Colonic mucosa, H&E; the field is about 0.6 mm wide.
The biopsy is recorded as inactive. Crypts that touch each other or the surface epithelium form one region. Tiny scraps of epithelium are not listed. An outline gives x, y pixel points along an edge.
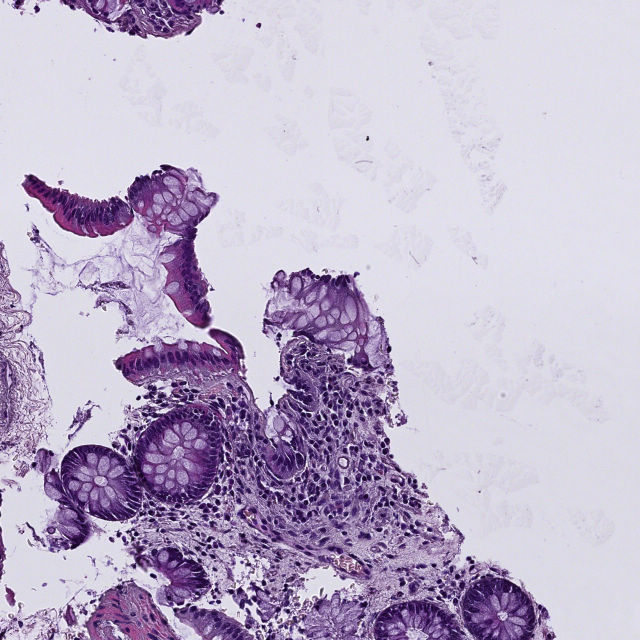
Epithelium makes up about 35% of the tissue, in 9 regions, 5 cut by the border.
Epithelium:
(68, 0) (71, 4) (79, 9) (92, 15) (95, 18) (107, 23) (115, 21) (123, 16) (133, 0)
(168, 0) (180, 14) (186, 17) (209, 10) (222, 2) (222, 0)
(30, 175) (24, 183) (27, 193) (61, 228) (80, 237) (109, 236) (142, 220) (151, 237) (163, 243) (157, 254) (166, 271) (163, 291) (189, 323) (213, 340) (162, 340) (116, 361) (123, 377) (136, 383) (168, 374) (223, 372) (239, 364) (243, 350) (238, 340) (211, 326) (209, 289) (196, 258) (198, 225) (214, 206) (213, 194) (176, 169) (140, 177) (123, 197) (108, 200) (79, 196)
(274, 274) (263, 334) (292, 331) (315, 345) (346, 353) (349, 364) (368, 372) (391, 362) (385, 325) (371, 313) (355, 274) (318, 275) (308, 268)
(208, 407) (191, 403) (163, 415) (138, 441) (130, 465) (109, 448) (88, 444) (72, 450) (57, 469) (54, 452) (40, 449) (31, 467) (43, 475) (44, 493) (58, 505) (46, 530) (49, 550) (78, 548) (91, 535) (92, 518) (130, 519) (144, 491) (171, 506) (200, 499) (215, 480) (224, 441)
(281, 398) (276, 404) (277, 416) (272, 432) (268, 433) (268, 412) (258, 407) (253, 410) (252, 432) (267, 467) (279, 477) (286, 478) (305, 465) (309, 448) (297, 416)
(134, 558) (141, 569) (154, 569) (167, 580) (166, 601) (180, 622) (202, 639) (255, 639) (235, 619) (220, 611) (199, 608) (190, 603) (200, 599) (210, 585) (203, 566) (170, 546)
(374, 626) (376, 639) (463, 639) (453, 616) (426, 600) (393, 605) (377, 618)
(463, 598) (462, 617) (475, 639) (533, 638) (537, 625) (534, 605) (515, 584) (502, 578) (485, 578)